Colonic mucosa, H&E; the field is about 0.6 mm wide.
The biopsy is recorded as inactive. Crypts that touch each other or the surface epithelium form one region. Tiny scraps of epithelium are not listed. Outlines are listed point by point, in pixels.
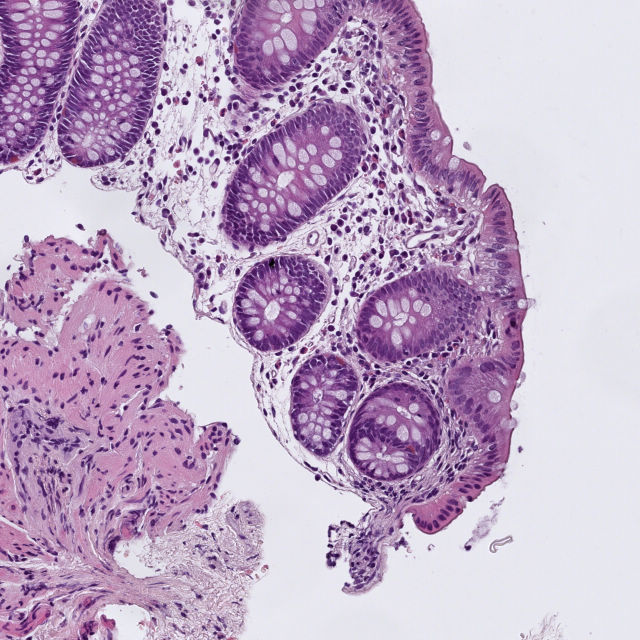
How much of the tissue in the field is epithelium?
About 35%.
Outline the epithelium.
(77, 0) (0, 0) (0, 165) (26, 159) (49, 129) (75, 51)
(158, 0) (106, 0) (91, 28) (57, 129) (64, 158) (80, 169) (125, 158) (146, 129) (168, 35)
(353, 107) (317, 104) (254, 145) (225, 189) (219, 228) (228, 241) (249, 250) (282, 242) (350, 184) (366, 145)
(245, 0) (234, 35) (235, 67) (249, 87) (261, 92) (288, 82) (349, 21) (372, 18) (403, 79) (410, 161) (429, 185) (482, 216) (474, 259) (466, 270) (432, 265) (368, 295) (356, 322) (362, 350) (394, 363) (498, 321) (499, 346) (458, 366) (447, 381) (449, 402) (477, 441) (470, 463) (440, 497) (407, 511) (420, 531) (435, 534) (502, 479) (511, 452) (512, 396) (525, 362) (523, 323) (531, 306) (513, 210) (500, 186) (487, 186) (480, 169) (453, 153) (452, 134) (434, 99) (429, 37) (411, 0)
(315, 260) (300, 254) (280, 255) (258, 263) (244, 276) (234, 299) (233, 314) (253, 347) (263, 352) (287, 348) (316, 323) (333, 284)
(333, 354) (319, 354) (309, 359) (296, 372) (290, 387) (292, 432) (305, 449) (319, 458) (325, 458) (335, 450) (345, 414) (360, 383) (352, 366)
(408, 383) (378, 388) (354, 416) (347, 451) (356, 469) (372, 480) (396, 483) (421, 470) (440, 447) (440, 416) (430, 398)